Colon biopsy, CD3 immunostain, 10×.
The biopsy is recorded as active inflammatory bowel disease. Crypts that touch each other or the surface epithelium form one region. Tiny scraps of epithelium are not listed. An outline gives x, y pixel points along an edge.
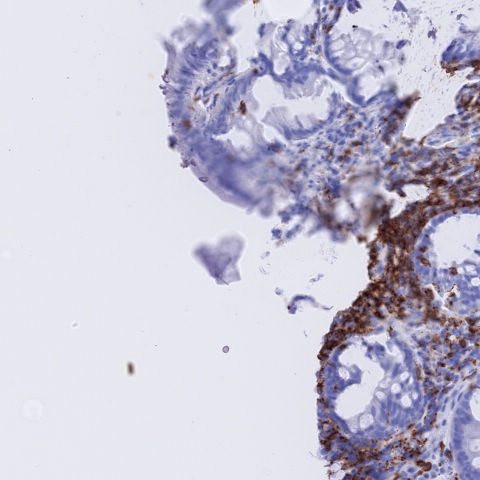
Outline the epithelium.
205,0 204,7 211,17 191,24 189,39 181,49 169,49 161,88 180,154 207,188 231,204 268,214 273,198 264,190 260,167 281,154 287,144 309,139 343,115 344,98 332,90 325,100 323,118 313,113 291,117 285,106 274,105 259,123 254,114 260,107 252,93 255,83 268,76 285,99 319,97 334,81 357,106 388,103 399,85 386,77 367,99 362,79 404,66 407,44 357,24 342,32 336,26 343,14 340,5 321,33 314,25 294,18 281,26 265,22 257,30 257,55 252,66 214,105 202,107 198,88 221,61 224,46 238,31 230,15 248,0
479,26 462,25 440,54 440,62 449,72 454,73 462,68 479,66
201,247 196,255 216,279 221,282 232,282 237,279 237,253 232,244
463,202 434,216 415,237 409,267 415,281 451,312 471,312 479,308 479,233 471,257 444,266 438,265 432,236 450,218 478,217 479,205
394,329 386,332 384,343 347,337 328,354 319,371 318,401 329,420 354,441 384,444 396,432 413,427 426,411 429,392 411,345; excluding 358,346 364,350 365,358 379,366 383,371 383,376 365,408 360,413 346,418 337,412 338,399 350,387 362,384 364,371 356,363 343,363 340,356 352,346
479,376 462,393 450,423 450,447 461,479 479,479 479,420 471,408 472,400 478,402
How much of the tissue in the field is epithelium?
About 40%.